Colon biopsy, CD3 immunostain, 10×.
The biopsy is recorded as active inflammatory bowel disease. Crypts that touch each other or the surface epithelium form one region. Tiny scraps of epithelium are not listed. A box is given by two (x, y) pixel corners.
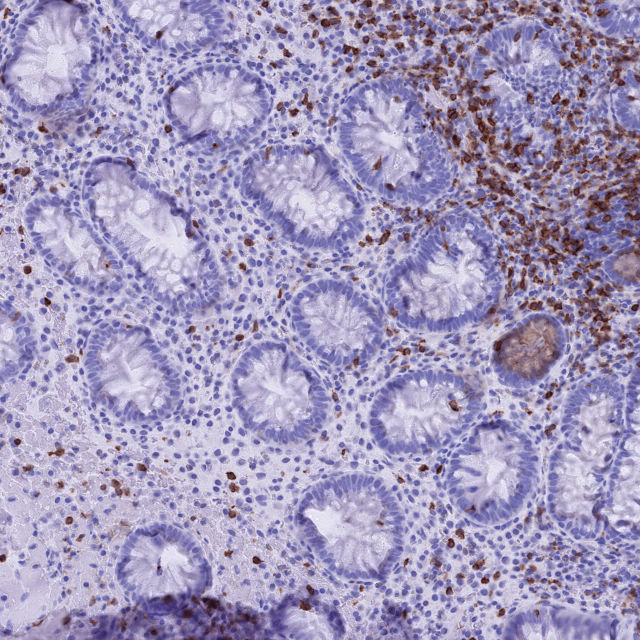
Epithelium makes up about 40% of the tissue, in 23 regions, 9 cut by the border.
Epithelium:
(0, 0)-(102, 119)
(107, 0)-(225, 55)
(162, 61)-(271, 155)
(339, 77)-(451, 205)
(469, 22)-(564, 113)
(580, 0)-(639, 37)
(615, 65)-(639, 130)
(25, 157)-(227, 319)
(240, 144)-(366, 250)
(383, 213)-(503, 333)
(605, 244)-(639, 288)
(0, 300)-(38, 384)
(84, 321)-(183, 425)
(231, 341)-(330, 447)
(291, 279)-(384, 368)
(368, 369)-(483, 455)
(492, 314)-(566, 388)
(547, 362)-(639, 540)
(295, 473)-(406, 580)
(446, 421)-(538, 524)
(116, 523)-(212, 616)
(261, 594)-(345, 639)
(503, 606)-(628, 639)